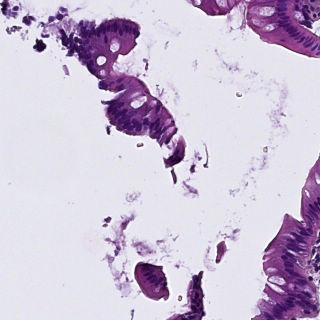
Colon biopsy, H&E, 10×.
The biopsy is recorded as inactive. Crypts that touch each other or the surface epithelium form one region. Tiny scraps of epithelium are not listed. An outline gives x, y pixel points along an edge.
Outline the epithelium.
82,25 75,50 101,89 114,94 106,103 110,122 129,135 147,136 171,152 168,165 179,161 186,146 183,138 174,137 178,128 173,117 143,82 119,67 118,57 135,48 140,28 124,18
188,0 212,16 241,9 248,26 267,43 319,58 319,34 312,30 300,0
319,156 301,191 301,218 287,215 264,250 265,297 253,319 315,317 319,312 317,291 308,279 308,259 319,233
139,262 134,273 143,293 155,300 167,299 170,292 162,268 149,261
200,274 194,277 189,286 186,296 185,311 171,319 202,319 205,308 204,294 200,284
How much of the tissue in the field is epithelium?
About 55%.